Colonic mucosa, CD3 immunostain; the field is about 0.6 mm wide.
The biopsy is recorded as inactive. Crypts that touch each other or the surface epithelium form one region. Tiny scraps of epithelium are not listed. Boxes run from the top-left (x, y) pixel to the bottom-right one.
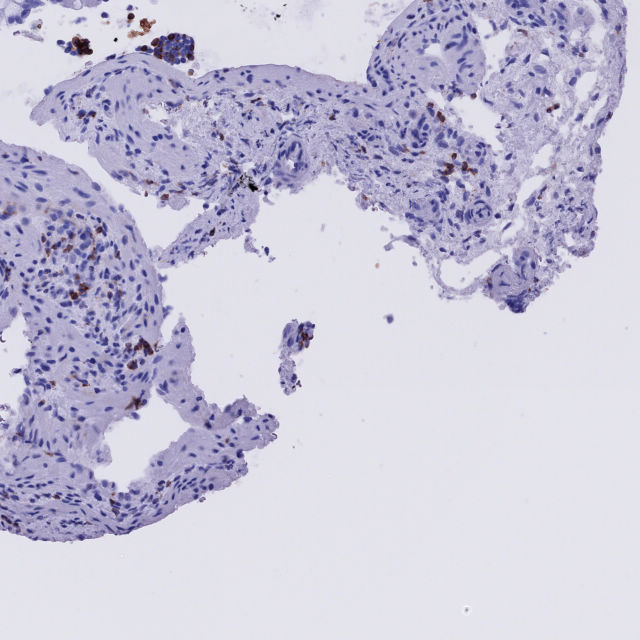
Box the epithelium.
(0, 0) to (39, 26)
(49, 0) to (111, 11)
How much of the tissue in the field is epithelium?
Under 5%.